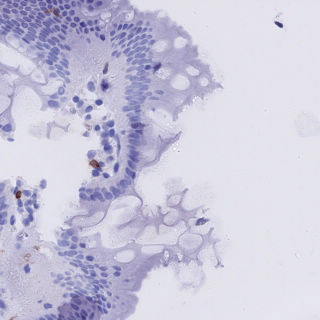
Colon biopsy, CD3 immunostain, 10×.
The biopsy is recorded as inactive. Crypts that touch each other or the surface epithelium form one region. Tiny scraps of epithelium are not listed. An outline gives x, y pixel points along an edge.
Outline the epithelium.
(0, 0) (0, 44) (33, 65) (25, 71) (0, 58) (0, 135) (16, 129) (20, 90) (32, 90) (44, 111) (59, 111) (83, 82) (104, 79) (123, 137) (118, 168) (80, 187) (49, 246) (48, 279) (61, 301) (18, 319) (127, 319) (143, 282) (166, 264) (163, 249) (141, 241) (165, 216) (148, 208) (137, 184) (180, 133) (159, 130) (150, 114) (176, 120) (214, 87) (210, 68) (184, 28) (130, 0); excluding (122, 208) (124, 211) (123, 218) (115, 226) (111, 234) (119, 242) (117, 244) (110, 245) (108, 247) (105, 246) (103, 244) (102, 235) (96, 228) (99, 227) (103, 223) (112, 209)
(6, 179) (0, 179) (0, 244) (11, 224) (15, 203) (15, 187)
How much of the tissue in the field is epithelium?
About 70%.